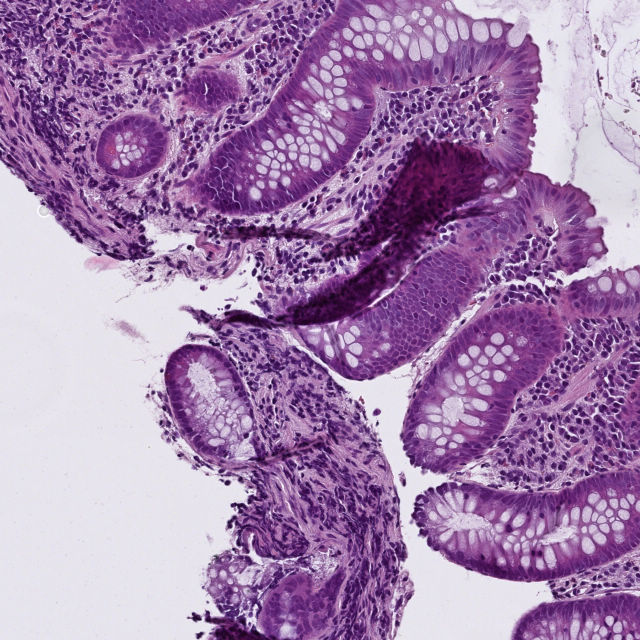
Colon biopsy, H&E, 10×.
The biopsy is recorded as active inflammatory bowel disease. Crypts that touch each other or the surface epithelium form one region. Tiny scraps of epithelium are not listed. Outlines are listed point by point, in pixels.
Epithelium:
(129, 113) (103, 131) (97, 144) (96, 161) (104, 172) (134, 181) (144, 178) (164, 163) (170, 137) (155, 119) (145, 114)
(111, 38) (117, 53) (126, 59) (227, 19) (260, 0) (124, 0)
(205, 67) (187, 78) (176, 94) (184, 106) (203, 114) (211, 114) (238, 98) (240, 84) (228, 71)
(454, 0) (340, 0) (267, 112) (232, 135) (187, 182) (187, 196) (214, 211) (273, 213) (313, 193) (348, 163) (371, 127) (377, 89) (479, 76) (501, 83) (493, 146) (435, 145) (421, 157) (430, 171) (464, 180) (458, 236) (372, 306) (382, 280) (380, 243) (361, 253) (355, 271) (301, 291) (276, 314) (295, 339) (351, 380) (388, 374) (432, 346) (467, 308) (494, 256) (546, 215) (558, 226) (556, 264) (569, 276) (608, 252) (589, 195) (531, 169) (534, 106) (543, 81) (539, 47) (530, 34) (514, 41) (514, 24) (475, 18)
(178, 349) (166, 364) (164, 382) (188, 444) (238, 469) (263, 460) (261, 427) (234, 363) (206, 345)
(553, 310) (506, 306) (476, 317) (451, 339) (404, 420) (401, 438) (411, 463) (453, 471) (496, 441) (516, 396) (560, 351) (565, 331)
(639, 264) (627, 269) (604, 269) (574, 280) (562, 296) (564, 309) (587, 317) (631, 315) (639, 309)
(639, 382) (631, 393) (627, 409) (629, 421) (626, 428) (627, 435) (639, 442)
(639, 471) (598, 474) (545, 493) (445, 482) (417, 498) (412, 517) (428, 545) (460, 566) (513, 582) (552, 581) (639, 547)
(343, 552) (327, 543) (269, 564) (220, 556) (209, 570) (208, 591) (223, 627) (209, 639) (315, 639) (335, 613) (347, 576)
(639, 596) (543, 603) (522, 618) (512, 639) (639, 639)
Epithelium makes up about 45% of the tissue, in 11 regions, 7 cut by the border.